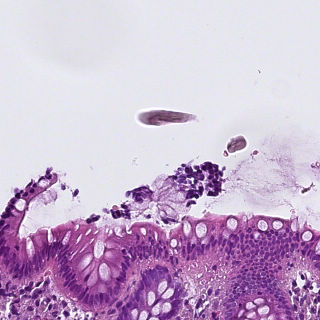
Colonic mucosa, H&E; the field is about 0.3 mm wide.
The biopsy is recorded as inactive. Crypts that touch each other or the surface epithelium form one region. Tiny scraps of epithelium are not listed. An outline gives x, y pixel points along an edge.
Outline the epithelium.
(0, 215) (3, 271) (19, 281) (49, 272) (60, 293) (86, 310) (113, 305) (141, 268) (116, 319) (174, 319) (186, 295) (180, 270) (191, 266) (221, 271) (221, 319) (296, 319) (289, 270) (304, 267) (319, 281) (319, 231) (296, 218) (193, 218) (161, 207) (161, 226) (142, 222) (106, 231) (72, 221) (21, 236) (30, 204) (58, 181) (51, 168) (18, 191)
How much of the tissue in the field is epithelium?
About 55%.